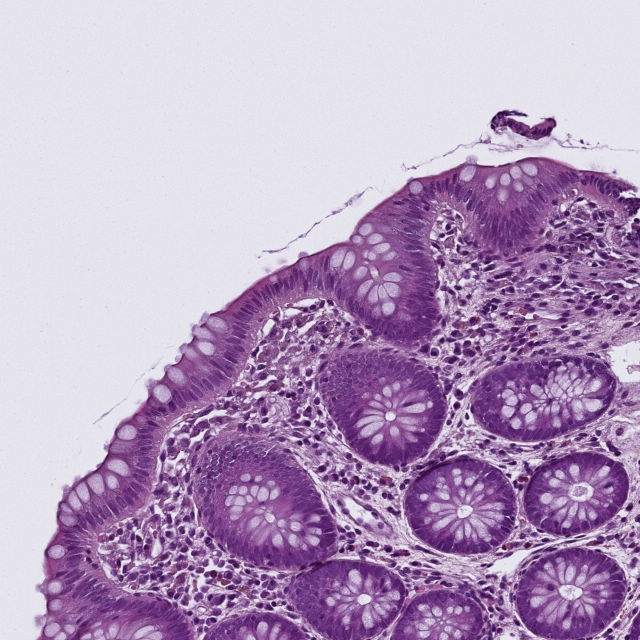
Colon biopsy, H&E, 10×.
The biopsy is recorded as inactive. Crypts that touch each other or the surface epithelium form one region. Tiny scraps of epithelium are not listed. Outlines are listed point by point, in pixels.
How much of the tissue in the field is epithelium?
About 55%.
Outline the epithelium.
490,124 493,130 498,128 509,129 527,139 539,140 551,135 556,126 556,121 550,117 542,123 530,127 513,119 512,113 504,110 500,111 492,119
632,185 546,157 499,165 467,161 411,179 361,219 348,239 302,256 205,315 180,358 149,384 146,401 116,428 104,461 64,491 56,532 44,552 39,588 45,613 37,639 195,639 181,610 127,593 96,560 98,540 147,502 164,437 183,414 236,382 271,315 303,300 332,299 385,341 409,347 429,337 440,318 432,232 446,210 457,211 487,249 521,254 551,212 580,197 634,216 639,199
332,354 319,368 318,386 350,447 367,461 385,466 403,465 426,453 448,411 432,373 413,360 378,349
618,382 604,364 585,356 511,363 476,383 471,412 494,434 526,443 550,440 598,420 614,401
201,451 194,487 201,522 232,554 255,565 293,570 316,562 291,593 316,631 329,639 366,639 398,617 392,639 480,637 485,618 466,593 438,589 408,602 407,588 390,570 366,561 331,560 337,526 315,483 285,448 262,441 254,425 225,430
431,464 414,479 404,500 414,534 436,550 463,557 499,547 517,519 517,499 504,475 470,455
619,462 596,452 572,452 541,465 523,497 527,518 542,531 562,538 603,526 621,510 629,493 630,481
204,639 307,638 294,623 278,614 250,612 213,628
620,565 585,547 547,555 523,573 516,587 516,610 526,627 540,637 594,635 616,617 625,600 627,583